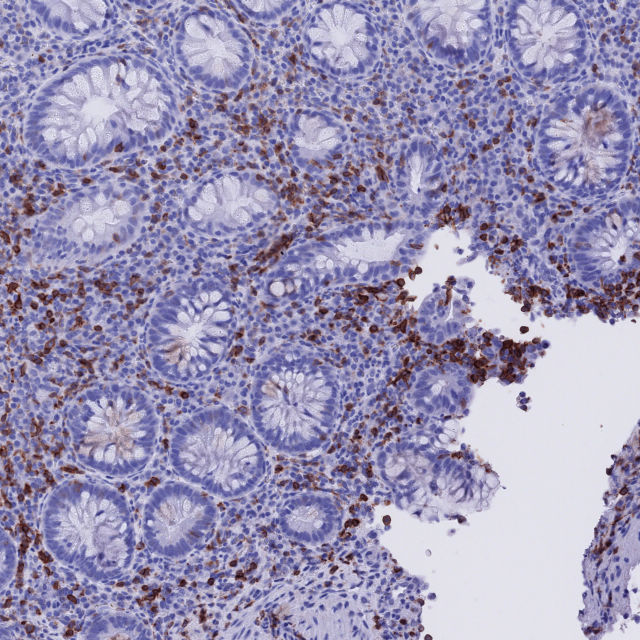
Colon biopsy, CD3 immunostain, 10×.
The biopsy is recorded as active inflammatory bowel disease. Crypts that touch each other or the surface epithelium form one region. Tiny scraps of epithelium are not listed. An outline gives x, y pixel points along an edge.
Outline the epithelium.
175,91 139,57 82,62 44,88 25,137 43,159 83,167 164,138 179,115; excluding 83,107 93,99 101,99 105,105 115,107 117,109 117,111 111,112 109,114 109,116 105,119 99,116 91,115 88,117 87,113 83,110
28,0 49,29 67,35 97,33 113,15 110,0
186,14 177,25 174,39 178,60 206,87 238,87 247,79 252,59 246,36 219,11 201,7
235,0 253,19 264,22 281,17 298,0
302,109 291,119 286,142 299,166 309,172 321,172 342,158 350,139 345,127 326,112
324,3 307,15 301,33 308,57 339,78 363,73 379,53 378,30 372,15 349,0
407,0 413,34 438,59 454,66 468,66 480,59 492,37 490,0
512,0 505,37 520,71 538,83 560,82 574,74 585,62 588,49 586,23 578,9 567,0
605,87 559,98 547,110 538,132 545,173 575,197 611,192 629,161 633,126 626,104
140,193 108,185 54,204 37,225 35,261 62,267 92,262 120,248 141,230
275,184 254,172 218,172 203,179 185,201 183,216 196,233 245,233 276,208 279,192
435,146 416,138 395,163 396,196 406,218 350,225 299,247 267,277 265,299 284,304 330,285 414,275 432,237 429,217 446,189 445,163
638,199 626,199 587,219 574,233 570,253 585,282 615,291 638,272
216,281 182,284 156,306 148,348 153,365 169,380 206,376 232,348 237,307 229,290
286,348 261,365 251,396 253,422 277,450 304,454 318,449 333,432 339,386 332,369 315,354
455,361 438,362 420,376 413,403 426,415 411,437 387,445 377,456 380,475 398,507 423,522 452,521 488,510 501,485 492,464 453,449 461,435 458,418 470,408 474,395 470,373
473,278 461,275 451,295 438,282 432,286 413,318 414,329 420,338 429,344 440,344 461,337 467,331 475,306 470,296 476,285
61,486 43,515 48,548 61,562 94,580 110,582 124,576 135,549 133,518 124,498 98,484 75,481
99,384 81,396 69,414 73,446 89,467 123,476 150,461 158,421 148,398 135,388
183,484 157,491 144,512 142,527 147,544 167,558 182,557 195,549 214,528 217,515 211,499
191,416 176,430 170,446 170,460 178,473 222,498 251,491 265,471 260,441 236,415 223,409
309,493 287,503 278,515 278,523 289,538 313,546 328,540 336,532 340,511 327,496
0,528 0,590 10,581 16,567 16,548
85,639 152,639 149,628 143,622 120,613 100,614 93,620
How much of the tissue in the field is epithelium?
About 35%.